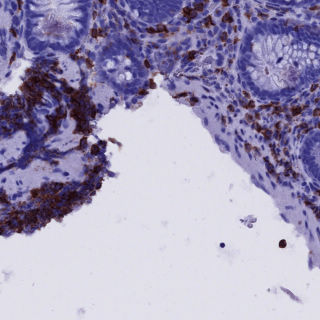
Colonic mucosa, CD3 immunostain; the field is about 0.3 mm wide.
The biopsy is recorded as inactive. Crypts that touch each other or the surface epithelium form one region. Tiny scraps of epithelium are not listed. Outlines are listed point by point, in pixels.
Epithelium:
25,0 24,38 32,51 68,54 87,37 95,0
116,38 104,45 98,53 96,76 102,87 109,87 122,95 134,95 145,87 150,73 135,47 126,39
126,0 140,19 153,24 168,20 181,9 183,0
318,27 291,20 263,21 244,37 237,68 255,96 291,96 319,79
317,130 312,132 304,141 301,160 309,176 319,182 319,131
Epithelium makes up about 20% of the tissue, in 5 regions, 4 cut by the border.